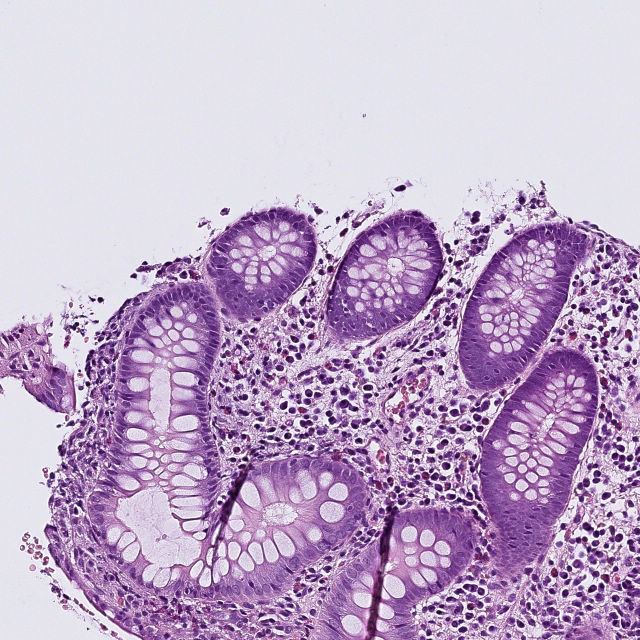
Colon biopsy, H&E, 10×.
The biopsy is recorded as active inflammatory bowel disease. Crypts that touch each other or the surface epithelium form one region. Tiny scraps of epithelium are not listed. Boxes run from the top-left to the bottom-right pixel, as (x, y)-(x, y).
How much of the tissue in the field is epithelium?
About 45%.
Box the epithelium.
(88, 208)-(367, 603)
(326, 210)-(445, 342)
(458, 223)-(590, 392)
(34, 366)-(77, 415)
(479, 349)-(600, 577)
(313, 508)-(476, 639)